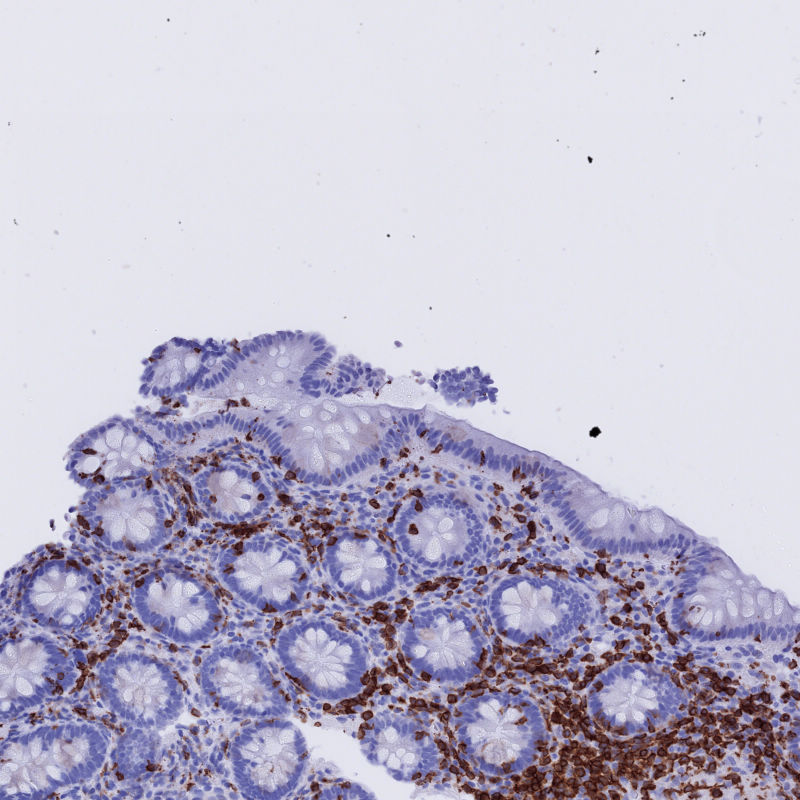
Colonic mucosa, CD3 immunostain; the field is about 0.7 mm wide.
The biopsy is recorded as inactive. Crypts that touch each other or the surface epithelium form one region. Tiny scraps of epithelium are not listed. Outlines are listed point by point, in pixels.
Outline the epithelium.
67,452 69,477 84,491 76,522 92,539 129,554 150,553 171,535 156,480 177,449 232,436 261,448 293,481 320,489 424,453 533,490 566,536 601,559 675,561 670,620 681,635 699,644 749,642 799,660 799,606 658,506 614,496 562,461 427,405 381,402 393,382 386,370 353,354 340,357 316,331 282,329 226,346 174,336 143,361 139,395 160,407 138,406 134,418 115,415
497,390 488,386 492,380 488,375 482,374 476,366 459,372 455,369 438,372 430,382 435,390 440,389 449,400 453,401 462,398 470,403 477,399 494,401
196,481 201,503 212,517 220,521 250,520 270,505 269,489 260,476 250,469 234,464 216,464
461,491 420,495 400,515 396,524 400,546 422,566 459,567 484,548 481,512
51,639 17,635 0,643 0,723 20,720 26,711 73,684 75,666
41,562 20,583 24,612 36,623 59,631 75,632 91,626 105,602 105,583 99,575 72,559
137,583 135,607 140,618 175,642 205,642 222,619 210,586 174,562 168,562
224,553 219,562 221,576 248,604 282,613 304,599 308,573 300,557 284,545 257,539 239,542
279,639 277,654 286,672 307,693 340,700 360,689 367,657 349,634 324,620 306,620
328,543 325,562 329,574 349,597 372,601 384,597 393,589 397,565 392,554 380,542 370,536 347,531
406,624 401,653 422,677 443,684 461,684 481,673 486,660 485,641 473,620 462,610 452,607 424,609
492,593 490,611 498,632 525,648 569,637 592,613 589,597 556,577 516,575
105,739 94,728 75,723 7,737 0,743 0,799 46,799 88,780 105,764
124,652 103,664 98,689 103,701 129,725 113,753 116,773 127,780 148,776 161,759 158,732 179,717 184,707 184,683 156,657
216,649 197,675 204,702 235,716 258,719 230,746 235,779 253,798 281,799 308,769 306,739 287,719 288,699 261,657 244,646
360,726 358,739 365,758 383,767 394,780 416,782 436,768 436,738 423,723 405,715 373,715
465,700 453,721 459,746 473,763 490,773 511,775 528,770 545,755 547,724 532,701 517,692 498,690
589,686 589,709 595,722 620,736 654,731 686,705 682,685 675,675 650,664 622,663 601,669
798,715 793,721 787,733 787,743 789,755 792,760 799,767 799,715
311,799 377,799 373,793 354,782 337,782 319,791
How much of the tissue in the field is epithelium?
About 55%.